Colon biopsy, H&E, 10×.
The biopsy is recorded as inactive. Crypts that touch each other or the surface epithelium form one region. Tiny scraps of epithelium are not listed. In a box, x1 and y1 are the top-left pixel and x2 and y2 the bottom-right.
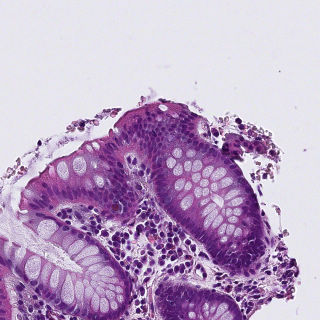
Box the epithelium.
x1=0 y1=99 x2=267 y2=319
x1=156 y1=281 x2=245 y2=319
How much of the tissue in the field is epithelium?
About 55%.